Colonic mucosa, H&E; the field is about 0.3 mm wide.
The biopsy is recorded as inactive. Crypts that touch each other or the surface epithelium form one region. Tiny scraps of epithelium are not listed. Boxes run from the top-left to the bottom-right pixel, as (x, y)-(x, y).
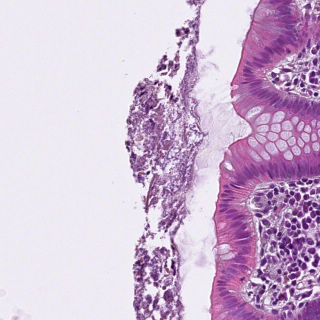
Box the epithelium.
(210, 0)-(319, 319)
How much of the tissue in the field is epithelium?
About 35%.